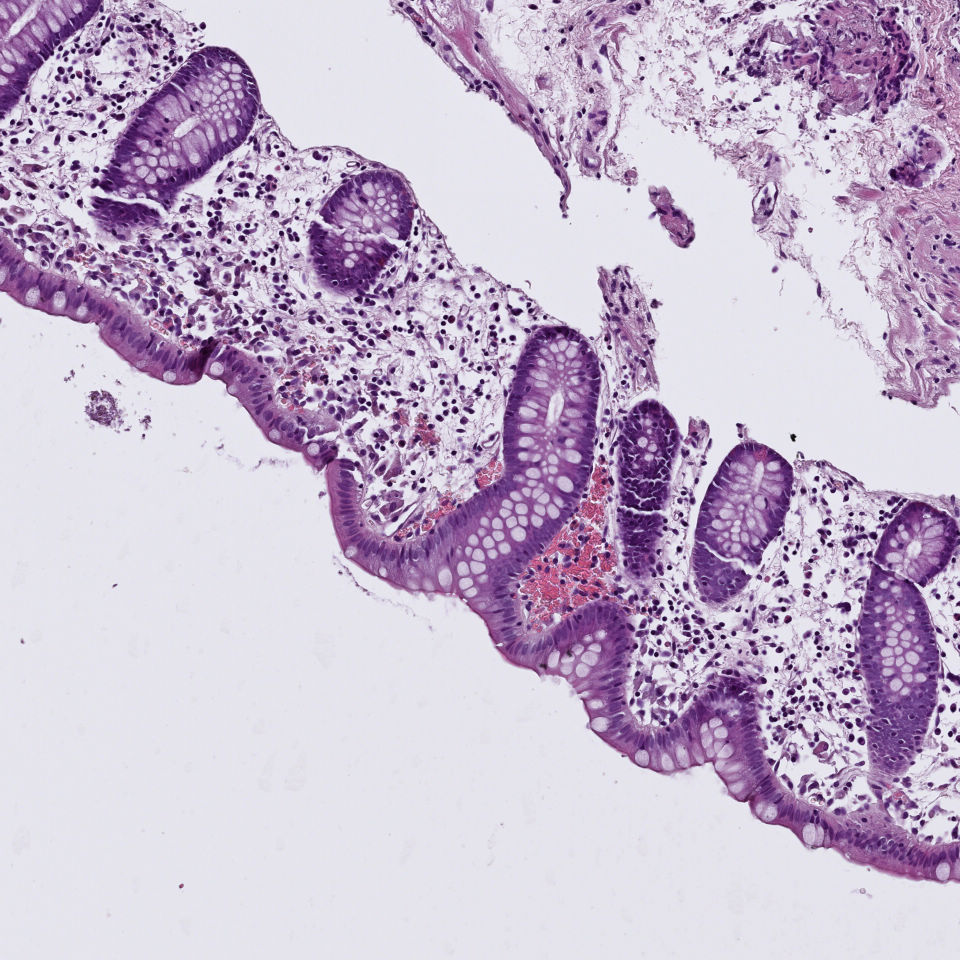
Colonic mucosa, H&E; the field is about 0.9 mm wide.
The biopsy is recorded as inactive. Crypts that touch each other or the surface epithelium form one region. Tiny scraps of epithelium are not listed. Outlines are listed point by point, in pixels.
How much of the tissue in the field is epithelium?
About 35%.
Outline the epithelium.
104,0 0,0 0,122 18,104 31,77 97,14
228,47 194,53 119,136 95,184 105,195 91,199 93,220 107,236 123,241 158,228 183,189 246,140 261,95 249,66
0,233 1,293 25,308 93,324 109,347 151,378 173,386 204,376 221,382 268,441 299,453 324,475 346,559 409,593 461,600 485,623 508,662 563,678 579,695 590,729 635,765 668,776 710,764 732,798 763,823 789,830 805,847 832,849 894,876 959,884 959,841 920,841 893,821 881,800 865,812 836,818 789,792 765,755 758,698 745,680 722,677 674,724 645,725 628,706 633,630 622,607 597,601 549,629 525,623 518,583 574,516 595,457 602,374 599,358 578,331 542,327 522,351 503,418 502,475 422,536 394,541 369,527 357,464 340,456 337,441 328,437 336,430 333,421 318,411 281,406 260,359 216,342 187,350 115,298 40,268
389,171 352,177 311,224 312,269 320,286 335,295 368,289 410,236 414,199 403,179
655,399 643,401 629,413 618,438 618,536 624,573 636,583 652,574 657,560 661,511 671,493 681,442 676,421
764,443 738,445 719,467 701,503 690,565 700,597 708,606 723,604 741,593 750,580 744,567 761,562 790,510 793,469
920,501 886,528 860,614 860,663 872,706 870,785 877,794 921,752 938,700 940,648 922,590 949,564 959,529